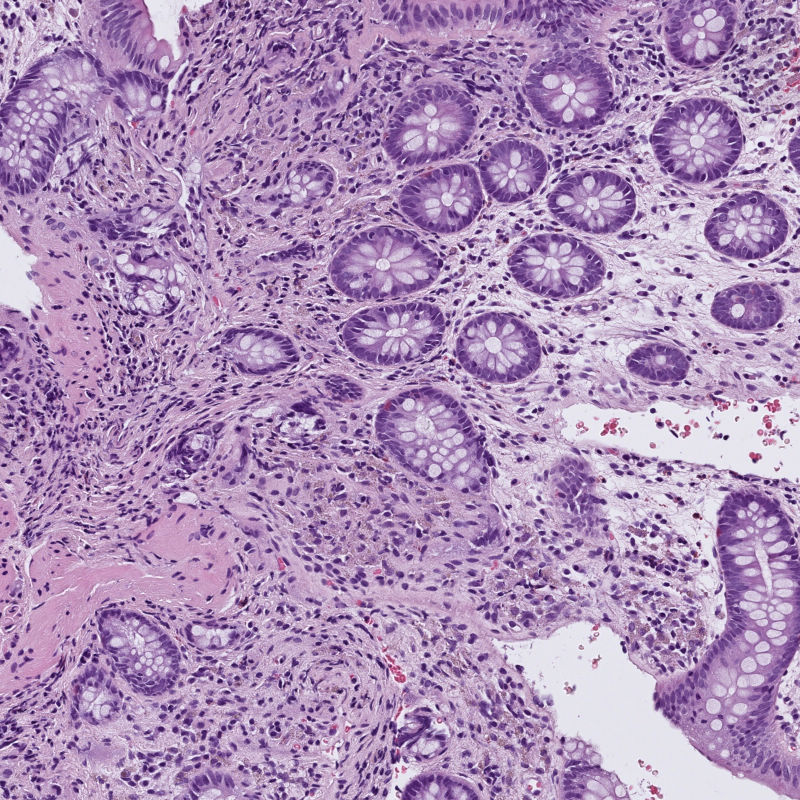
Colon biopsy, H&E, 10×.
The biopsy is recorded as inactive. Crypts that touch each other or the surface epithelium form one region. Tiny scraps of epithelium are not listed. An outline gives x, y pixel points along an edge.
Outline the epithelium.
183,15 177,18 180,54 175,58 172,45 156,37 144,0 86,0 86,49 66,48 41,57 1,105 0,186 20,200 36,195 76,128 87,124 92,114 98,117 110,109 138,128 158,118 166,108 170,81 192,46
348,87 341,80 328,80 315,93 309,95 306,102 310,107 320,110 327,109 344,97
366,0 380,26 400,39 506,33 542,42 525,93 544,122 575,133 600,125 614,105 609,73 588,33 628,8 655,6 665,13 672,57 703,69 733,44 738,19 729,0
455,83 446,79 424,82 390,113 383,145 398,168 415,170 458,154 470,141 479,113 472,99
691,98 663,114 650,143 664,171 703,186 727,175 741,156 745,138 738,117 725,103
92,218 89,228 117,244 113,263 131,308 154,319 174,313 189,294 174,207 147,202
317,252 311,243 304,240 290,248 267,251 262,260 271,266 299,266 314,261
316,160 304,160 285,172 278,196 286,208 302,213 330,196 336,176 328,166
329,268 333,283 345,295 358,301 381,301 431,286 441,273 442,262 411,232 378,226 355,236
546,159 529,142 506,139 486,153 478,171 467,164 452,164 415,175 402,190 399,202 407,217 420,228 455,235 476,219 485,201 484,189 505,205 533,196 545,180
508,256 510,272 523,289 556,301 594,290 606,271 597,251 563,234 544,233 525,239
549,195 548,208 554,218 575,231 594,236 616,233 630,222 637,208 632,186 607,170 576,173 565,178
782,207 761,192 739,194 713,212 704,235 725,257 743,261 767,257 787,238 789,221
210,348 214,354 223,356 240,372 252,378 267,377 287,370 300,358 296,346 284,334 247,326 227,330 221,340
317,381 323,391 334,400 354,403 363,397 364,390 362,386 349,376 331,374
445,318 438,307 424,302 377,306 353,316 345,325 343,340 348,350 366,363 378,367 411,364 442,344
463,328 455,354 476,378 512,384 529,378 540,367 543,350 537,333 513,314 482,314
627,359 627,366 631,373 643,380 655,383 673,383 683,379 690,366 682,351 671,344 663,342 646,343 637,348
786,305 773,286 751,281 735,284 720,292 714,299 711,314 717,323 727,328 757,333 773,327 785,313
289,408 291,412 301,415 307,419 314,418 319,414 314,403 310,399 304,397 296,400
380,407 375,434 399,466 462,499 488,488 495,459 450,390 407,388
562,455 545,472 554,511 566,528 586,538 599,537 607,525 591,464 579,455
741,489 718,513 724,630 693,669 657,682 651,699 708,760 799,799 799,755 777,727 779,685 799,649 799,547 781,506
103,611 98,618 100,641 118,673 135,693 148,698 168,693 183,671 179,650 169,634 131,609
185,627 187,640 193,648 202,653 220,653 230,650 241,638 241,632 235,625 214,617 194,618
91,664 71,683 70,715 102,729 119,717 123,694 103,665
419,708 404,717 394,735 393,745 417,760 432,760 447,750 451,736 439,713
562,748 559,799 630,799 628,793 618,792 622,783 602,766 600,755 590,744 573,737
181,799 263,799 245,780 223,770 207,770 188,779
400,799 482,799 467,781 439,770 415,777
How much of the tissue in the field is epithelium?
About 30%.